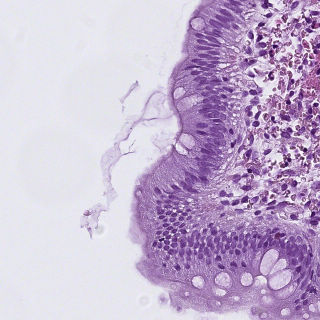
Colonic mucosa, H&E; the field is about 0.3 mm wide.
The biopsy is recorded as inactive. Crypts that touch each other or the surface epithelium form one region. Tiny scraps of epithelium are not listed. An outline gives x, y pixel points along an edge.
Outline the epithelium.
(203, 0) (170, 77) (175, 142) (133, 195) (143, 267) (200, 311) (235, 310) (253, 295) (256, 319) (319, 319) (319, 235) (229, 220) (206, 204) (229, 155) (232, 67) (256, 3)
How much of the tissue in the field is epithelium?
About 55%.